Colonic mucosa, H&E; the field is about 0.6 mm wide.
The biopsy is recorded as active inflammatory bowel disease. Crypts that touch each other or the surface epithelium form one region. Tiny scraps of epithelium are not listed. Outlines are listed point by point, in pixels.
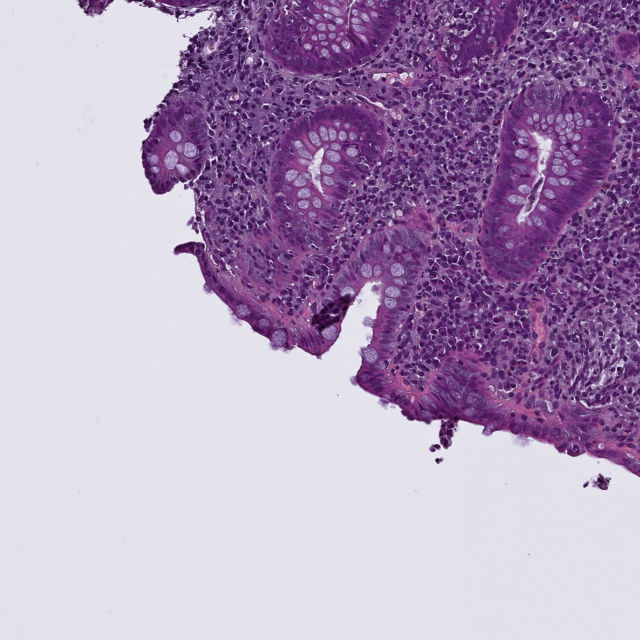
Epithelium:
(194, 98) (165, 109) (142, 147) (144, 173) (158, 193) (195, 178) (208, 156) (205, 110)
(360, 106) (312, 111) (290, 127) (278, 146) (270, 175) (272, 218) (253, 233) (277, 285) (334, 242) (344, 224) (345, 200) (387, 145) (382, 124)
(265, 50) (304, 76) (362, 64) (387, 41) (409, 0) (291, 0) (269, 24)
(522, 0) (469, 0) (473, 13) (470, 32) (450, 32) (439, 46) (438, 60) (445, 73) (456, 78) (466, 75) (499, 52) (516, 28)
(597, 94) (544, 84) (524, 92) (510, 108) (480, 238) (484, 263) (495, 278) (506, 283) (528, 278) (570, 216) (601, 188) (612, 166) (618, 126)
(619, 33) (615, 37) (614, 41) (620, 54) (626, 58) (634, 56) (637, 53) (637, 39) (629, 33)
(176, 248) (176, 253) (198, 259) (207, 288) (238, 319) (269, 340) (275, 350) (299, 348) (316, 356) (329, 350) (340, 336) (349, 308) (370, 283) (378, 296) (378, 308) (355, 378) (365, 391) (395, 404) (413, 421) (468, 422) (492, 433) (506, 432) (550, 444) (563, 453) (587, 453) (606, 459) (639, 477) (637, 454) (571, 422) (550, 422) (528, 415) (496, 396) (477, 366) (461, 355) (445, 358) (425, 387) (406, 388) (393, 375) (391, 355) (399, 325) (412, 303) (429, 249) (430, 226) (423, 216) (397, 220) (371, 237) (336, 278) (309, 323) (300, 326) (287, 323) (218, 275) (203, 244) (188, 242)
Epithelium makes up about 40% of the tissue, in 7 regions, 4 cut by the border.